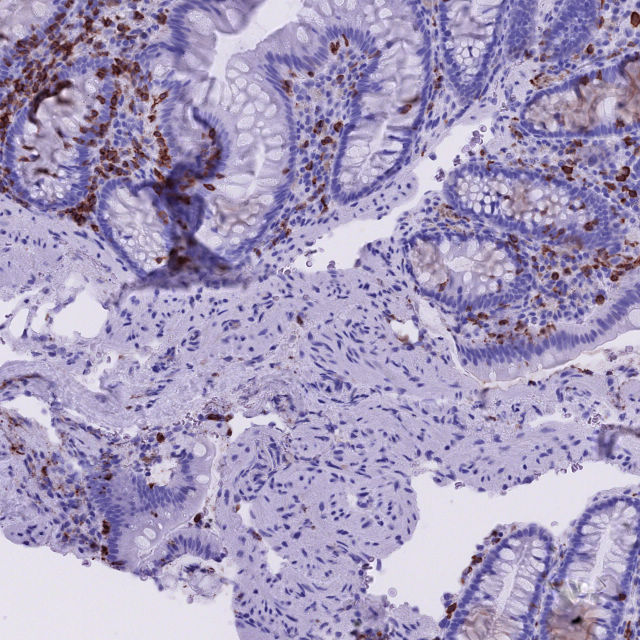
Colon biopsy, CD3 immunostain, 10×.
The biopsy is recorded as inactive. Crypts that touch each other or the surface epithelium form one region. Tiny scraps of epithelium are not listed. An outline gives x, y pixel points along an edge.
Epithelium makes up about 40% of the tissue, in 12 regions, 8 cut by the border.
Epithelium:
(74, 0) (0, 0) (0, 94) (19, 65) (60, 27)
(105, 54) (89, 52) (67, 61) (17, 115) (5, 137) (2, 167) (22, 200) (40, 209) (75, 205) (95, 190) (93, 153) (121, 95) (113, 60)
(418, 0) (305, 0) (309, 16) (234, 52) (223, 80) (209, 74) (218, 35) (241, 34) (268, 0) (179, 2) (135, 61) (167, 173) (161, 181) (114, 177) (101, 187) (94, 216) (106, 245) (152, 289) (170, 289) (193, 267) (239, 269) (298, 181) (294, 86) (349, 49) (367, 64) (329, 190) (345, 208) (380, 191) (407, 166) (436, 83) (433, 36)
(540, 0) (438, 0) (445, 75) (459, 102) (469, 105) (482, 97) (506, 23) (509, 56) (529, 54)
(639, 51) (538, 92) (523, 105) (521, 125) (537, 137) (565, 139) (639, 131)
(600, 0) (569, 0) (543, 36) (541, 54) (547, 61) (562, 60) (578, 54) (599, 27)
(402, 248) (403, 269) (412, 287) (455, 312) (504, 310) (530, 289) (526, 262) (488, 233) (419, 232)
(443, 186) (457, 213) (536, 240) (611, 258) (624, 252) (628, 225) (613, 205) (541, 171) (471, 162) (454, 170)
(639, 271) (586, 323) (463, 344) (457, 350) (459, 364) (486, 384) (519, 382) (527, 374) (562, 366) (622, 334) (638, 330)
(204, 436) (191, 438) (174, 455) (175, 466) (166, 482) (102, 467) (91, 474) (90, 496) (101, 520) (110, 567) (150, 579) (186, 557) (212, 563) (227, 558) (228, 548) (218, 537) (198, 528) (179, 528) (201, 507) (211, 487) (215, 447)
(639, 500) (615, 496) (582, 514) (546, 599) (539, 639) (616, 639) (639, 548)
(548, 530) (536, 524) (520, 527) (487, 554) (444, 639) (529, 639) (556, 547)